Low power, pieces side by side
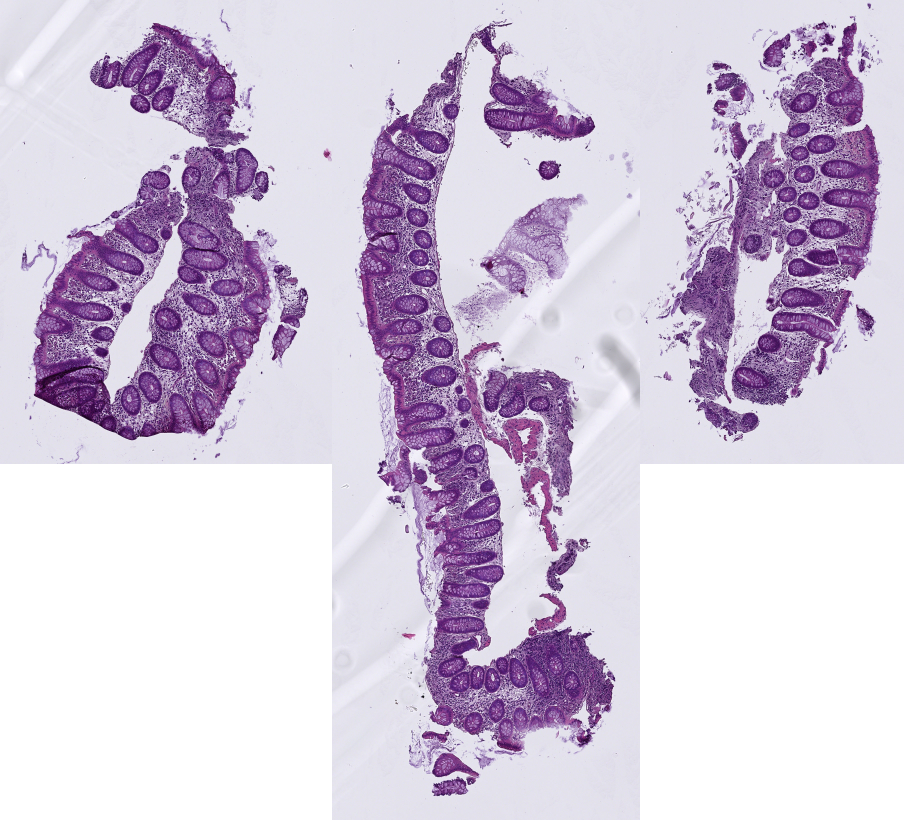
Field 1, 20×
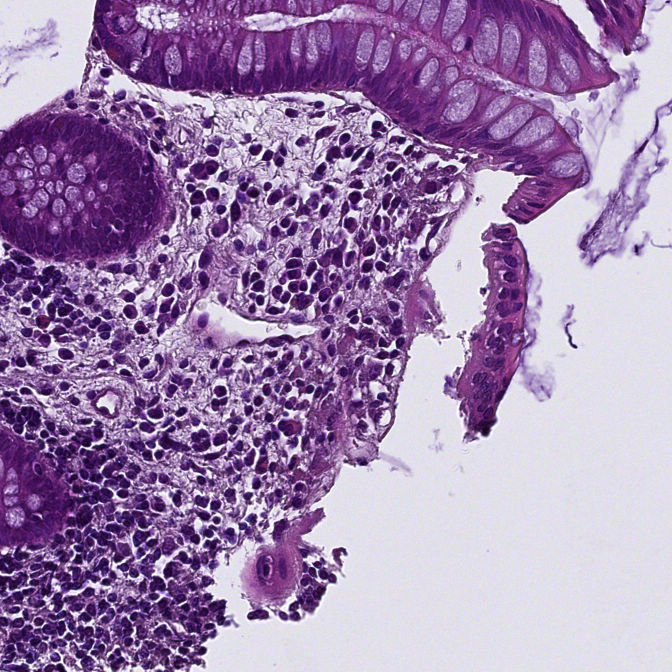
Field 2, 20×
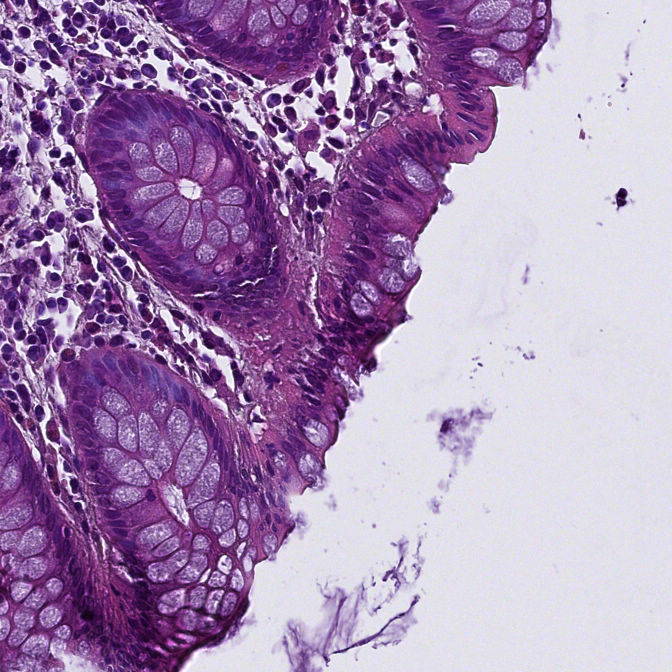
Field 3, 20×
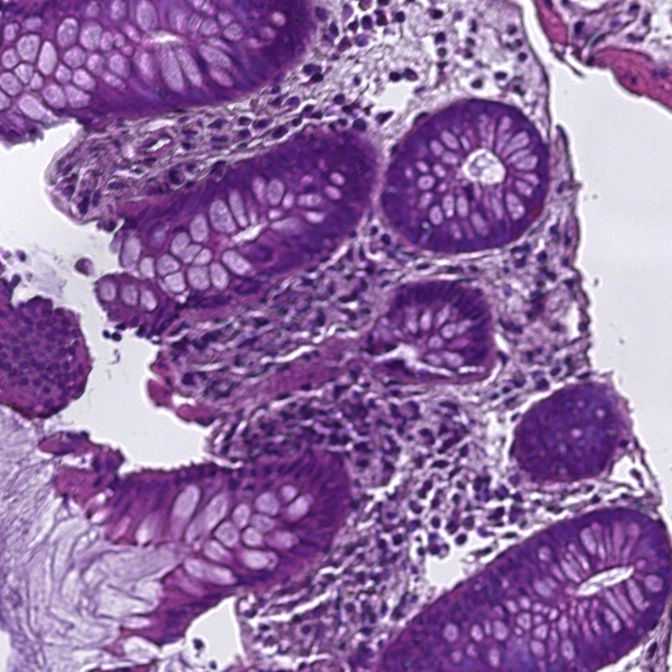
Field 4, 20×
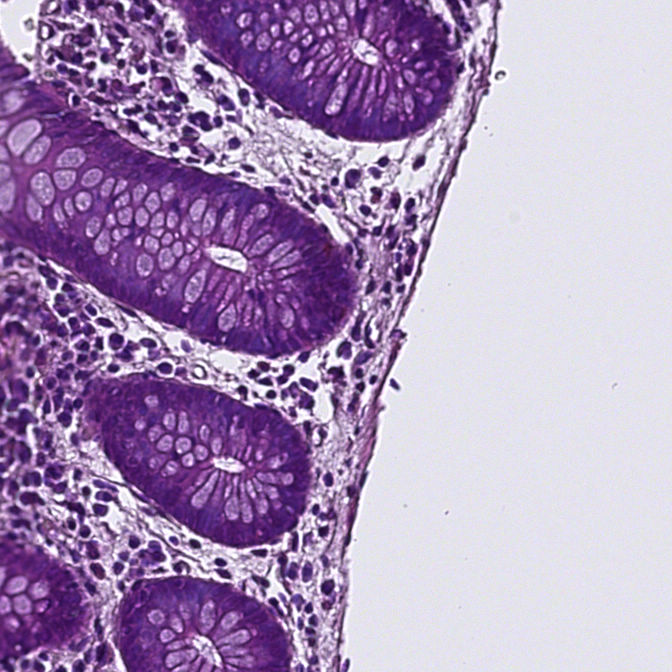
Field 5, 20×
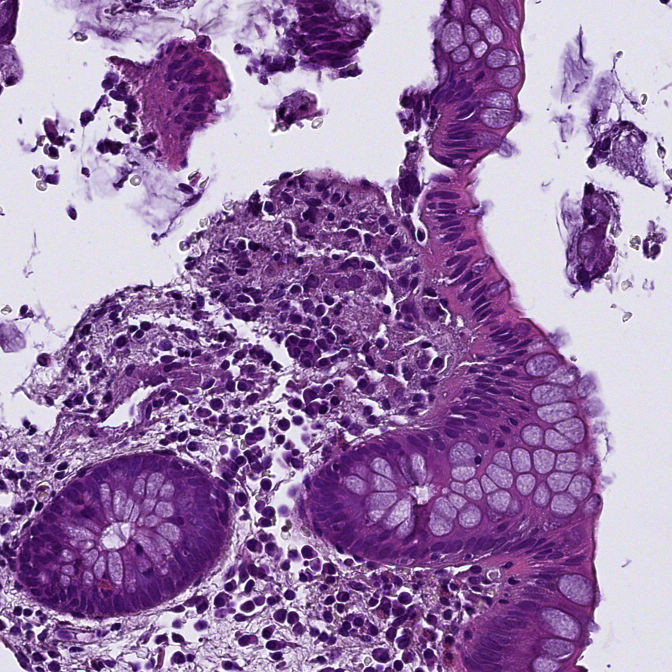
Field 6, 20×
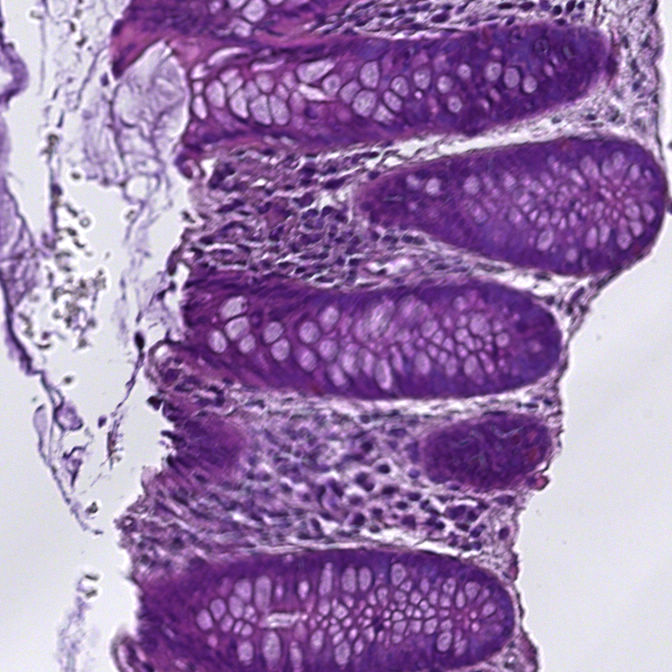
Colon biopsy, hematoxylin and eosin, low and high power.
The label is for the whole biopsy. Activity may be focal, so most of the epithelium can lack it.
Inactive: the epithelium is free of neutrophils.